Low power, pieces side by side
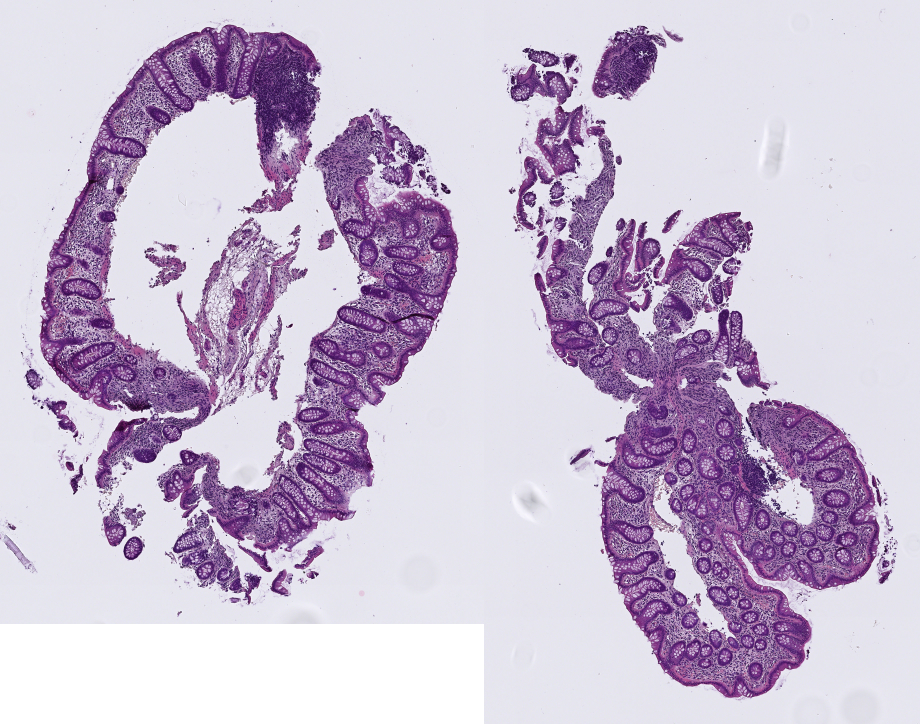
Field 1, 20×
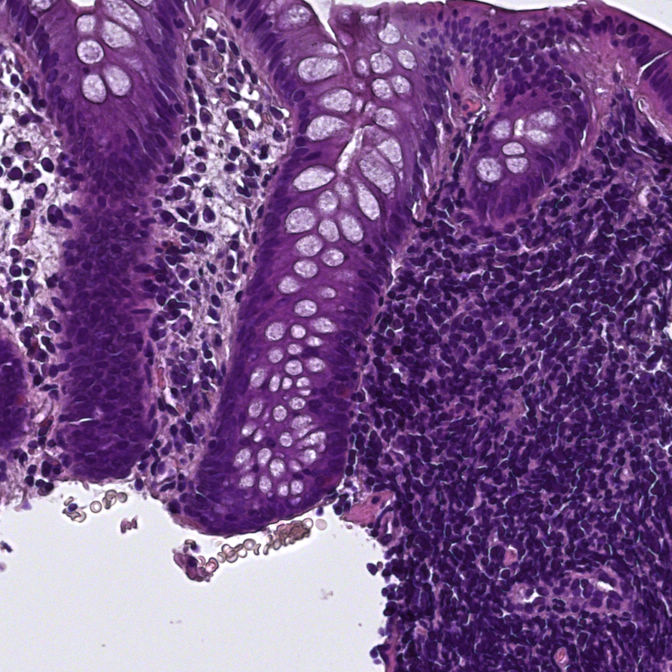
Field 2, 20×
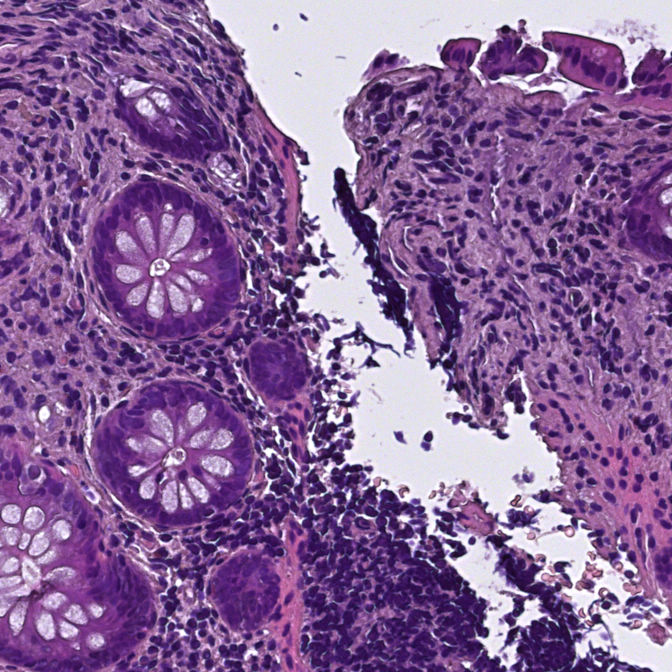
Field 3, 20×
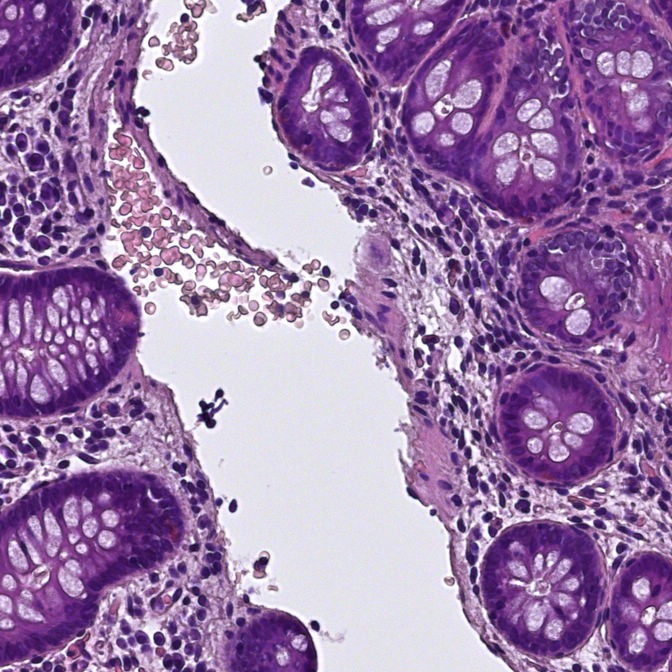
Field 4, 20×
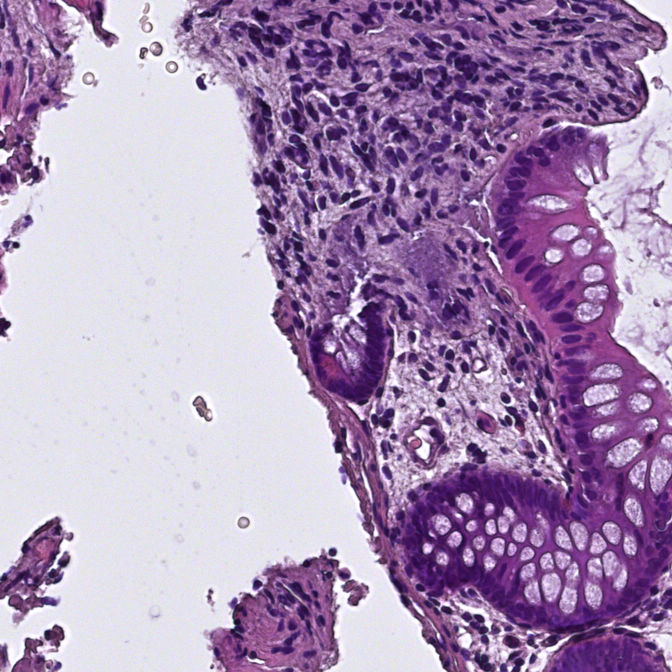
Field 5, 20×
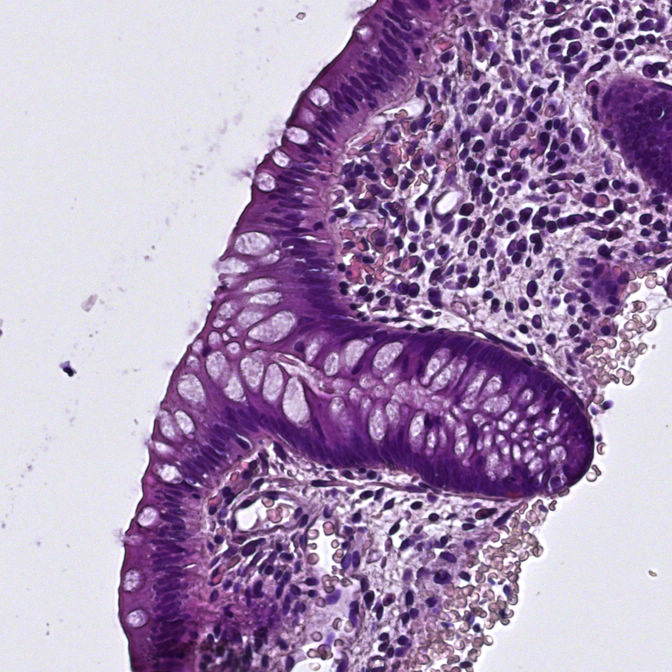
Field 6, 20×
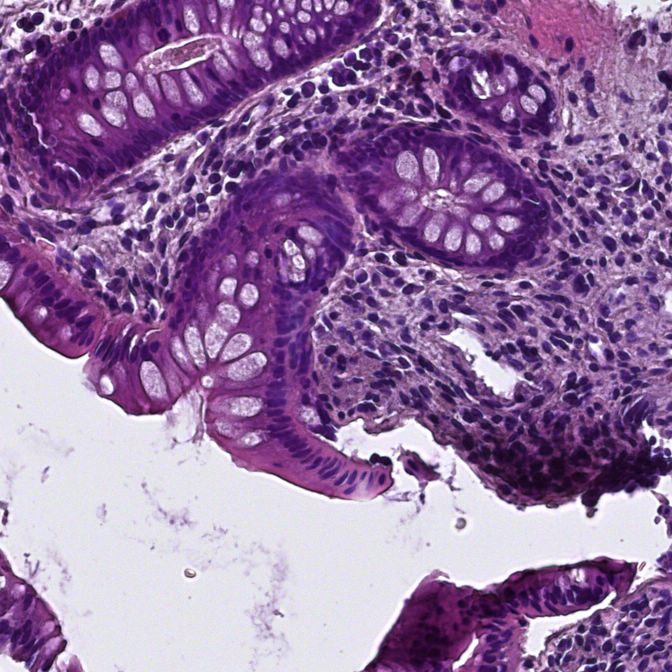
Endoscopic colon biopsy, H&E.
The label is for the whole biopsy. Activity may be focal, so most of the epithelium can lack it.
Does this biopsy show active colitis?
Inactive: the epithelium is free of neutrophils.